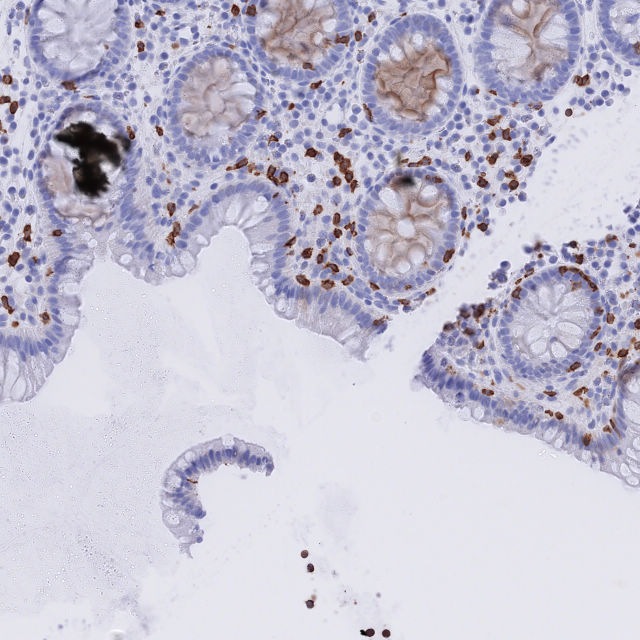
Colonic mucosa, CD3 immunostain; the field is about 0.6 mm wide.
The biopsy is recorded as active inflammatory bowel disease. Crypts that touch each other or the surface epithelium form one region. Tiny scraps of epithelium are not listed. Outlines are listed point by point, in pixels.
Epithelium makes up about 55% of the tissue, in 11 regions, 6 cut by the border.
Epithelium:
61,113 34,164 51,251 46,308 34,330 0,329 0,407 30,402 64,360 83,320 82,299 67,287 79,286 99,257 110,253 136,279 159,286 190,274 198,254 226,226 246,238 255,285 280,318 344,347 354,343 349,353 360,361 388,329 385,318 343,289 293,273 295,215 268,181 220,188 160,242 165,224 141,192 141,151 133,130 100,101 79,102
26,17 34,61 68,86 105,75 129,52 132,23 126,0 37,0
220,47 192,57 166,99 175,148 199,168 218,168 245,150 267,104 267,92 246,61
245,0 245,31 259,60 276,77 318,79 342,60 352,27 347,0
427,14 393,23 370,51 363,69 367,115 394,136 421,137 442,125 464,85 464,65 453,35
494,0 473,50 480,81 510,104 550,100 562,91 579,60 583,27 577,2
598,0 598,23 610,47 627,60 639,63 639,0
423,169 387,175 367,194 351,226 360,269 390,294 431,283 451,262 459,243 462,220 456,192
421,354 414,379 456,410 466,408 478,423 533,437 616,477 626,487 639,489 639,358 617,376 611,418 601,429 592,430 526,398 480,386 434,346
574,267 552,267 533,276 505,305 498,340 504,361 520,379 545,382 567,375 601,333 601,293
264,447 237,437 229,442 215,438 187,449 165,471 159,494 161,520 179,541 183,553 189,556 190,547 203,541 204,530 199,521 207,511 197,489 200,476 211,474 221,465 263,472 268,477 275,464